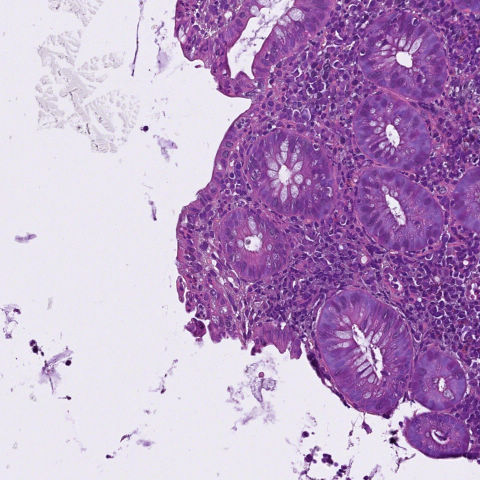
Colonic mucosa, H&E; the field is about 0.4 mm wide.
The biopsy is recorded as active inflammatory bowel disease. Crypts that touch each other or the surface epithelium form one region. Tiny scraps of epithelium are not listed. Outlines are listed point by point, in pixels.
Epithelium makes up about 45% of the tissue, in 9 regions, 2 cut by the border.
Epithelium:
(334, 0) (293, 0) (292, 5) (285, 8) (285, 12) (276, 21) (254, 56) (251, 65) (252, 78) (243, 71) (239, 71) (232, 78) (226, 55) (241, 35) (247, 21) (270, 0) (244, 0) (233, 17) (213, 34) (205, 32) (198, 23) (196, 11) (199, 0) (176, 2) (172, 18) (173, 36) (179, 42) (182, 53) (191, 61) (201, 60) (217, 82) (217, 89) (222, 93) (238, 98) (247, 97) (250, 100) (250, 106) (233, 122) (219, 146) (210, 182) (198, 193) (194, 201) (181, 210) (176, 225) (178, 275) (175, 287) (178, 299) (184, 304) (186, 311) (195, 313) (186, 329) (197, 341) (200, 341) (206, 334) (216, 343) (224, 338) (235, 339) (240, 336) (239, 322) (232, 302) (213, 275) (205, 268) (198, 245) (199, 217) (217, 197) (226, 178) (230, 159) (245, 126) (261, 106) (269, 85) (272, 68) (298, 47) (304, 45) (322, 27)
(369, 98) (354, 117) (358, 146) (380, 164) (406, 171) (422, 165) (432, 148) (427, 124) (410, 106) (391, 95)
(378, 19) (359, 45) (364, 75) (378, 86) (418, 101) (439, 96) (448, 79) (442, 40) (424, 21) (407, 13) (389, 13)
(232, 211) (217, 233) (219, 249) (241, 277) (252, 281) (279, 273) (291, 250) (290, 239) (281, 225) (253, 207)
(261, 138) (247, 160) (248, 177) (257, 197) (284, 215) (306, 219) (326, 215) (335, 201) (337, 187) (328, 156) (310, 141) (287, 130) (276, 130)
(367, 170) (360, 179) (355, 199) (364, 229) (381, 245) (396, 252) (415, 253) (432, 245) (446, 223) (446, 215) (433, 196) (394, 171)
(465, 175) (455, 186) (451, 195) (452, 216) (462, 227) (479, 234) (479, 168)
(253, 326) (251, 333) (253, 344) (251, 351) (253, 354) (261, 353) (269, 345) (272, 345) (279, 352) (287, 351) (293, 358) (297, 358) (301, 354) (301, 340) (290, 326) (274, 326) (266, 322)
(330, 298) (319, 318) (316, 343) (339, 391) (356, 409) (384, 417) (395, 410) (411, 381) (412, 396) (426, 410) (406, 422) (407, 442) (436, 460) (464, 457) (470, 448) (467, 427) (449, 413) (467, 391) (467, 376) (457, 361) (429, 350) (415, 364) (416, 345) (407, 325) (391, 307) (362, 290)